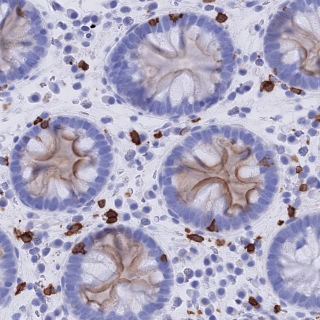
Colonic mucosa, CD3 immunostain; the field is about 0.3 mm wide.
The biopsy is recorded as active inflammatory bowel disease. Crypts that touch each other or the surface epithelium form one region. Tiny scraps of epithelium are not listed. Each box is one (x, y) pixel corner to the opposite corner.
Epithelium makes up about 50% of the tissue, in 8 regions, 5 cut by the border.
Epithelium:
(0, 0) to (49, 85)
(10, 115) to (115, 212)
(106, 12) to (237, 117)
(158, 125) to (280, 233)
(263, 0) to (319, 91)
(0, 228) to (18, 306)
(62, 226) to (174, 319)
(266, 212) to (319, 309)